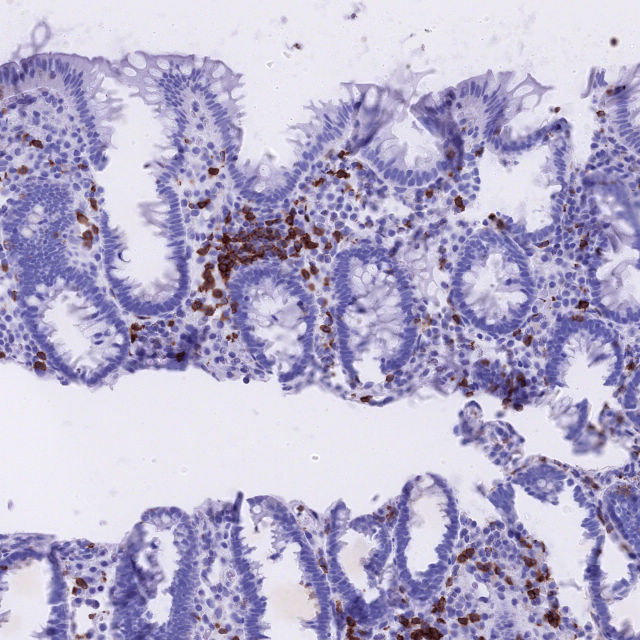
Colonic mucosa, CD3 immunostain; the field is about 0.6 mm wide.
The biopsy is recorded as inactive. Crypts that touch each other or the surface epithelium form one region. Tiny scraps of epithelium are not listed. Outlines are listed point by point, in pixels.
Epithelium:
(0, 65) (0, 103) (11, 95) (39, 87) (57, 91) (77, 117) (86, 138) (88, 157) (98, 171) (108, 164) (106, 150) (113, 146) (114, 128) (103, 123) (119, 120) (125, 108) (122, 98) (112, 96) (115, 89) (102, 86) (106, 77) (135, 88) (130, 96) (151, 106) (162, 123) (167, 141) (155, 147) (175, 152) (171, 156) (155, 155) (145, 164) (152, 170) (149, 173) (154, 177) (157, 200) (143, 202) (140, 213) (147, 225) (159, 229) (156, 235) (166, 240) (165, 259) (171, 268) (163, 274) (164, 280) (144, 286) (117, 275) (127, 264) (123, 255) (127, 239) (119, 227) (110, 225) (107, 211) (99, 216) (104, 274) (121, 305) (134, 315) (169, 312) (181, 303) (189, 289) (191, 248) (178, 189) (186, 164) (190, 108) (195, 100) (209, 118) (232, 186) (242, 197) (260, 206) (274, 206) (287, 198) (310, 166) (347, 136) (354, 154) (390, 182) (408, 187) (425, 184) (461, 161) (463, 139) (456, 121) (458, 115) (474, 116) (490, 150) (498, 155) (517, 156) (546, 146) (549, 154) (540, 168) (545, 176) (543, 184) (546, 188) (560, 187) (549, 195) (545, 215) (550, 222) (529, 230) (523, 216) (515, 220) (503, 215) (499, 232) (481, 229) (458, 256) (450, 291) (461, 314) (478, 329) (494, 335) (518, 328) (535, 300) (535, 280) (529, 264) (509, 237) (539, 242) (553, 233) (567, 195) (574, 144) (572, 125) (562, 117) (539, 125) (524, 125) (513, 135) (510, 122) (530, 109) (525, 99) (535, 95) (534, 108) (548, 89) (530, 73) (517, 83) (512, 70) (488, 70) (436, 93) (426, 93) (416, 101) (404, 90) (386, 83) (345, 82) (342, 86) (347, 100) (340, 98) (337, 104) (322, 101) (320, 107) (311, 103) (307, 107) (313, 112) (309, 120) (288, 126) (288, 130) (302, 132) (295, 139) (288, 138) (294, 145) (295, 159) (288, 166) (276, 167) (261, 161) (240, 161) (241, 118) (245, 112) (237, 103) (242, 96) (233, 97) (232, 92) (242, 86) (241, 76) (219, 59) (140, 49) (110, 59) (44, 52) (43, 46) (37, 44) (27, 54) (18, 50); excluding (499, 254) (500, 255) (499, 259) (495, 259) (494, 258) (491, 260) (491, 264) (493, 267) (496, 283) (495, 284) (490, 283) (487, 288) (481, 290) (479, 292) (476, 292) (474, 289) (474, 286) (475, 285) (475, 280) (479, 277) (479, 271) (481, 269) (487, 269) (488, 268) (487, 261) (492, 254); excluding (409, 113) (435, 139) (434, 145) (436, 148) (435, 151) (428, 149) (426, 156) (416, 156) (412, 164) (408, 164) (405, 160) (408, 151) (407, 145) (403, 143) (400, 145) (398, 138) (392, 132) (393, 125) (402, 122)
(593, 69) (587, 79) (589, 93) (601, 95) (615, 133) (639, 155) (639, 62) (622, 67) (614, 80) (607, 80) (603, 69)
(26, 184) (1, 222) (18, 314) (60, 374) (98, 387) (125, 361) (129, 330) (96, 281) (72, 260) (68, 242) (77, 214) (69, 188); excluding (58, 297) (68, 302) (69, 313) (76, 318) (83, 330) (92, 331) (87, 336) (90, 341) (89, 348) (83, 355) (79, 355) (73, 361) (71, 360) (71, 352) (61, 349) (63, 343) (51, 340) (58, 330) (53, 323) (45, 320) (45, 313) (53, 308) (52, 303)
(362, 245) (339, 254) (331, 279) (341, 372) (350, 387) (370, 389) (373, 382) (362, 381) (354, 363) (373, 346) (384, 376) (406, 364) (415, 351) (417, 308) (430, 269) (423, 257) (404, 262) (383, 247)
(593, 174) (582, 183) (589, 228) (595, 238) (586, 266) (592, 300) (607, 318) (621, 324) (639, 321) (639, 302) (632, 296) (623, 297) (621, 292) (628, 267) (639, 272) (639, 208) (624, 183) (601, 173)
(255, 267) (237, 274) (227, 286) (232, 325) (265, 372) (275, 373) (282, 383) (301, 378) (312, 360) (317, 322) (313, 297) (293, 271)
(572, 314) (565, 316) (552, 331) (543, 370) (546, 389) (536, 403) (549, 407) (551, 418) (576, 451) (595, 454) (601, 451) (605, 440) (588, 420) (589, 402) (584, 398) (574, 402) (567, 395) (558, 400) (555, 397) (567, 385) (565, 376) (577, 352) (586, 355) (590, 367) (606, 364) (608, 373) (603, 378) (603, 384) (608, 387) (617, 381) (623, 366) (623, 355) (617, 338) (610, 330) (591, 318)
(638, 368) (625, 386) (623, 393) (622, 407) (628, 419) (635, 426) (639, 428) (639, 368)
(179, 507) (147, 509) (121, 546) (109, 591) (113, 639) (192, 639) (198, 533); excluding (147, 525) (153, 526) (156, 532) (170, 531) (173, 537) (172, 545) (176, 549) (176, 554) (178, 556) (175, 562) (177, 567) (173, 571) (170, 583) (166, 587) (166, 591) (171, 597) (167, 619) (161, 623) (152, 620) (152, 616) (148, 612) (148, 604) (150, 600) (156, 597) (158, 586) (166, 582) (167, 577) (158, 559) (159, 552) (161, 551) (161, 541) (157, 536) (153, 536) (150, 540) (146, 539) (148, 531) (145, 527)
(239, 492) (233, 500) (230, 513) (230, 549) (245, 608) (244, 639) (270, 639) (265, 633) (270, 629) (270, 624) (263, 619) (267, 610) (267, 598) (262, 593) (264, 577) (259, 571) (262, 565) (249, 557) (256, 547) (245, 543) (246, 537) (241, 534) (244, 529) (241, 524) (243, 494)
(249, 498) (246, 502) (254, 532) (259, 533) (261, 527) (271, 528) (272, 552) (269, 557) (272, 560) (278, 559) (288, 544) (295, 544) (299, 548) (293, 553) (301, 571) (301, 585) (314, 608) (313, 616) (302, 618) (300, 624) (305, 629) (311, 629) (316, 634) (316, 639) (331, 639) (328, 584) (301, 527) (287, 506) (275, 496) (256, 495)
(437, 473) (418, 474) (402, 488) (395, 569) (388, 579) (391, 543) (385, 519) (377, 513) (352, 517) (342, 501) (331, 508) (324, 527) (329, 578) (347, 614) (360, 624) (372, 625) (400, 599) (401, 589) (409, 600) (420, 603) (441, 589) (458, 533) (455, 491); excluding (348, 530) (352, 530) (364, 537) (367, 536) (376, 543) (376, 546) (372, 547) (368, 554) (359, 560) (359, 564) (366, 576) (367, 587) (364, 589) (356, 587) (350, 581) (344, 566) (340, 562) (339, 554) (348, 544) (341, 538); excluding (436, 497) (438, 509) (445, 521) (443, 524) (445, 530) (434, 549) (437, 560) (425, 570) (412, 572) (408, 566) (406, 551) (412, 539) (411, 530) (420, 522) (414, 506) (424, 497)
(574, 481) (563, 470) (543, 462) (515, 474) (510, 482) (492, 489) (489, 500) (507, 523) (512, 525) (517, 518) (514, 508) (515, 486) (542, 503) (555, 504) (564, 488)
(577, 485) (573, 490) (573, 499) (580, 508) (586, 511) (586, 515) (580, 524) (584, 529) (582, 533) (583, 541) (592, 542) (586, 558) (584, 577) (588, 585) (589, 598) (595, 612) (595, 619) (603, 634) (608, 638) (639, 639) (639, 631) (634, 631) (629, 620) (622, 621) (618, 629) (611, 623) (614, 617) (609, 609) (610, 605) (622, 601) (635, 587) (637, 580) (631, 574) (627, 578) (623, 577) (613, 583) (605, 582) (607, 575) (601, 568) (605, 536) (596, 508)
(617, 486) (604, 495) (605, 511) (624, 542) (639, 558) (639, 493) (627, 486)
(3, 559) (0, 562) (0, 608) (2, 595) (9, 589) (8, 582) (4, 577) (9, 573) (30, 567) (35, 562) (44, 561) (48, 566) (47, 570) (50, 574) (46, 603) (50, 606) (50, 611) (45, 626) (40, 631) (35, 632) (33, 636) (36, 639) (68, 639) (68, 624) (70, 619) (68, 587) (56, 556) (49, 551) (25, 548)
(496, 612) (490, 628) (490, 639) (533, 639) (520, 624) (515, 611) (505, 606)
Epithelium makes up about 50% of the tissue, in 17 regions, 12 cut by the border.